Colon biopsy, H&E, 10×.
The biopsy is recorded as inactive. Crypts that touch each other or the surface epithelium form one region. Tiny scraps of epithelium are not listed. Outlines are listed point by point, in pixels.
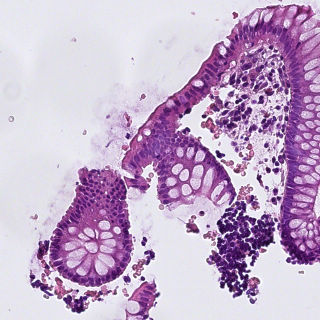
Epithelium makes up about 50% of the tissue, in 2 regions, 2 cut by the border.
Epithelium:
(311, 10) (276, 5) (242, 19) (240, 31) (220, 41) (187, 84) (139, 129) (118, 170) (85, 168) (79, 173) (75, 197) (51, 239) (50, 261) (63, 277) (98, 287) (125, 271) (134, 249) (127, 198) (130, 190) (147, 189) (142, 173) (149, 165) (157, 175) (158, 197) (167, 206) (188, 204) (193, 198) (206, 198) (218, 208) (234, 201) (237, 194) (227, 171) (180, 128) (180, 120) (219, 85) (243, 53) (260, 44) (279, 50) (289, 77) (281, 242) (302, 264) (319, 259) (319, 21)
(153, 281) (143, 283) (131, 296) (129, 300) (136, 304) (137, 308) (126, 312) (126, 316) (128, 318) (145, 319) (148, 316) (149, 310) (157, 297) (157, 286)